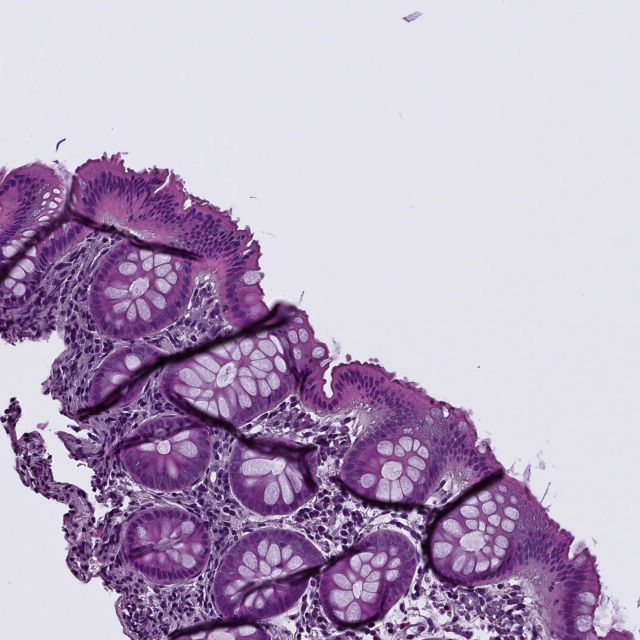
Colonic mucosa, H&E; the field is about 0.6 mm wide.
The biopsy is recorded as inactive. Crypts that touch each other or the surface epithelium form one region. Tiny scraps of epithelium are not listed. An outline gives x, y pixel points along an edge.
Epithelium:
0,170 0,306 7,310 24,306 50,268 107,222 138,235 114,248 94,276 89,308 103,334 154,333 186,310 199,276 216,282 225,330 171,356 148,345 119,350 90,384 90,400 103,412 132,402 166,367 161,389 186,416 152,419 121,444 136,482 163,492 190,485 209,463 210,428 239,427 290,396 321,416 360,409 366,427 342,466 352,496 369,508 408,512 443,477 461,487 426,528 423,556 435,578 467,587 528,576 554,639 634,639 598,631 595,556 509,475 468,415 378,365 332,368 305,313 266,303 260,246 226,213 164,170 109,160 67,179 40,163
135,516 123,542 125,558 135,570 164,584 182,583 201,572 212,538 198,518 176,507 157,507
237,443 229,475 236,496 246,507 264,516 278,516 315,495 318,464 310,447 256,436
168,639 271,639 265,622 289,611 320,569 320,600 332,623 342,630 370,626 410,587 416,549 405,536 380,530 325,561 295,532 258,530 236,543 216,575 214,601 224,620 180,627
Epithelium makes up about 60% of the tissue, in 4 regions, 2 cut by the border.